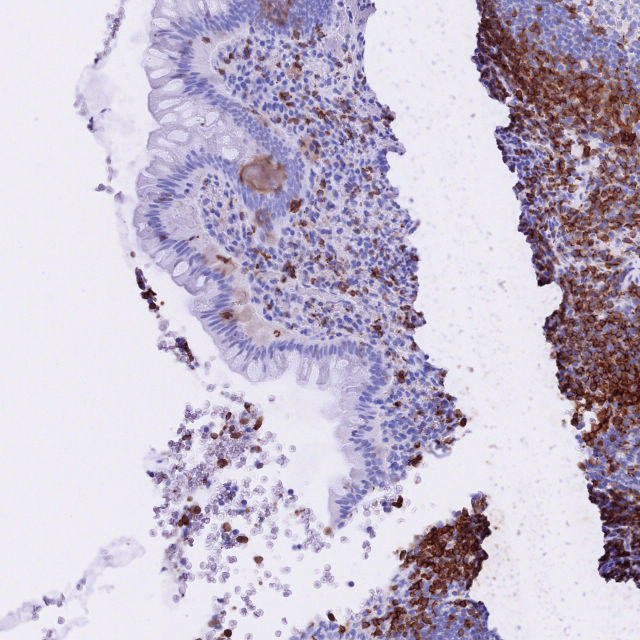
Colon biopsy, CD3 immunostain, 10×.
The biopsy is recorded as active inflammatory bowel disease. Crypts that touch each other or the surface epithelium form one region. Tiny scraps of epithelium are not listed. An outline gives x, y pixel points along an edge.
Epithelium:
155,0 144,53 148,59 142,66 151,87 147,106 158,126 148,133 148,164 136,176 132,225 138,244 191,296 193,315 233,372 249,378 255,369 261,381 277,378 289,369 293,355 301,382 309,380 314,366 320,387 339,376 336,437 352,465 340,487 329,491 329,529 340,530 385,480 378,407 388,381 383,358 372,346 352,339 271,339 250,304 241,271 203,233 194,203 202,178 218,173 232,183 268,236 299,206 306,180 301,154 267,120 226,94 210,68 209,52 248,28 276,37 318,37 335,24 336,2
Epithelium makes up about 20% of the tissue, in 1 region, 1 cut by the border.